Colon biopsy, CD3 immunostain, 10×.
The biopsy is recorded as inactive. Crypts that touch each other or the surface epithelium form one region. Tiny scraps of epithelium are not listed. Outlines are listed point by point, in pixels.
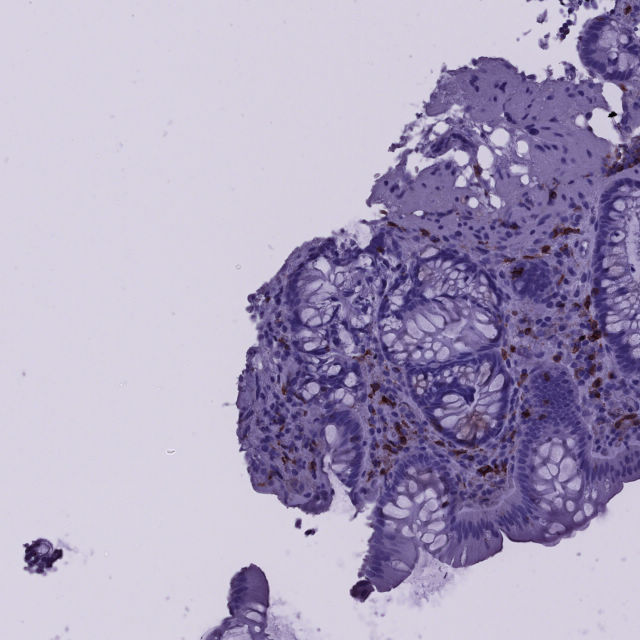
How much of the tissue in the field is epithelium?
About 50%.
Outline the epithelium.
616,0 613,9 587,23 577,50 584,66 605,80 637,85 639,0
467,255 428,245 406,261 398,241 382,231 365,247 329,237 299,251 284,294 294,355 283,390 312,417 307,449 319,475 299,505 303,511 329,509 331,477 357,509 364,507 360,417 368,392 354,358 372,337 440,435 475,448 500,432 511,390 498,351 503,292
625,176 601,199 591,287 608,352 623,373 639,374 639,180
639,444 594,456 572,378 542,364 528,382 512,492 497,506 463,510 448,464 423,451 406,455 382,485 358,573 365,578 351,594 363,600 374,586 399,586 425,555 467,568 499,553 506,540 555,545 639,480
523,258 509,268 510,290 519,300 534,303 550,289 552,276 548,266 541,260
39,538 26,547 25,560 30,567 42,573 53,565 62,555 62,552 49,541
260,568 247,565 232,578 227,615 205,639 222,639 244,625 249,639 276,639 269,630 270,588